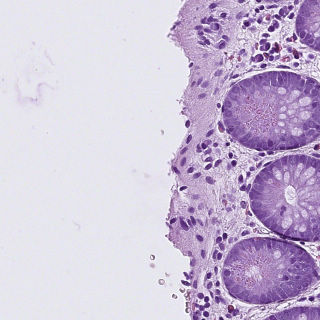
Colonic mucosa, H&E; the field is about 0.3 mm wide.
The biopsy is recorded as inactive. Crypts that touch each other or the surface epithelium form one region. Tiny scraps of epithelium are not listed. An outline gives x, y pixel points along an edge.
Epithelium makes up about 40% of the tissue, in 4 regions, 4 cut by the border.
Epithelium:
223,102 226,129 246,148 289,152 319,138 319,82 303,73 254,75 236,83
306,0 298,11 295,29 306,46 319,52 319,0
289,154 269,163 255,178 249,192 251,209 275,236 245,239 226,257 221,277 234,298 251,305 278,304 306,292 319,279 315,260 303,247 319,244 319,160
319,305 292,307 265,319 319,319